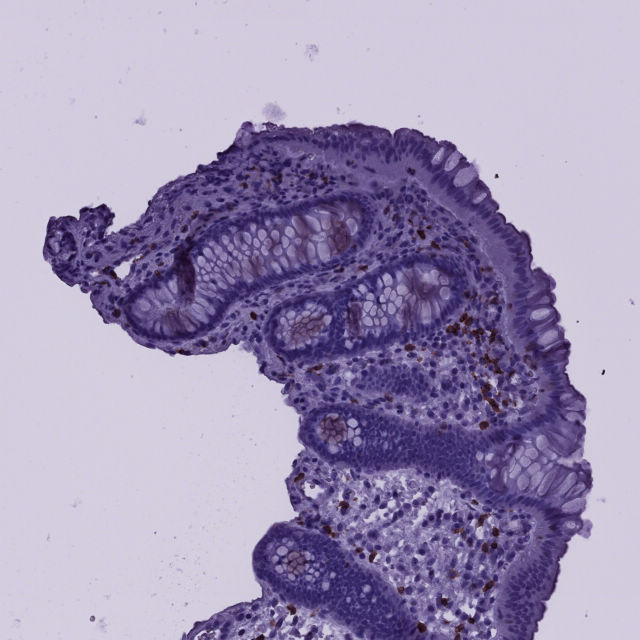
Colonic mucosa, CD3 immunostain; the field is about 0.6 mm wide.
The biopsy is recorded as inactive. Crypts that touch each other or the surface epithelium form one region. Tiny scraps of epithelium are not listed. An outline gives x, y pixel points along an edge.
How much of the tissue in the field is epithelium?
About 50%.
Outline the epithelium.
243,122 230,146 234,153 270,146 376,179 416,179 472,231 501,276 510,338 538,379 530,413 501,427 467,428 330,402 308,412 299,435 330,465 367,475 413,471 447,481 495,511 527,513 534,520 532,540 498,588 490,639 535,639 571,542 588,531 594,488 590,467 578,460 588,402 569,372 572,345 554,279 534,265 528,236 507,219 478,167 455,143 413,128 361,122 263,129
379,205 349,190 219,223 129,294 127,327 147,342 207,337 242,298 347,264 372,238
468,273 455,257 413,254 342,289 277,305 265,327 267,342 290,361 312,363 426,337 469,301
433,393 433,382 419,366 398,364 371,367 354,381 355,387 368,395 380,395 416,404 428,401
254,548 256,577 282,601 359,639 455,639 421,621 382,573 328,536 281,522